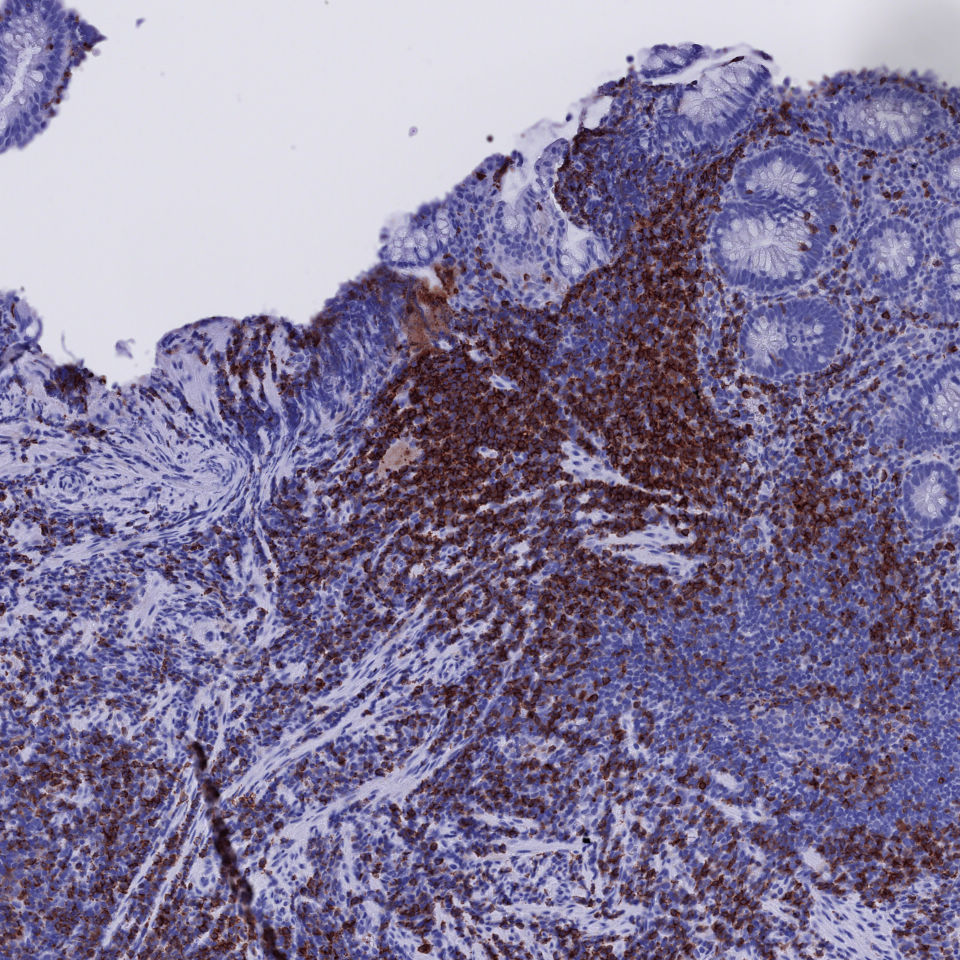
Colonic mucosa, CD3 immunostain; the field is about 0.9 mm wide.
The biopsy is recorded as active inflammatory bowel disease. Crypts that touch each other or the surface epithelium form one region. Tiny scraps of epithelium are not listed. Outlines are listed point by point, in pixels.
Epithelium makes up about 10% of the tissue, in 13 regions, 5 cut by the border.
Epithelium:
(61, 0) (5, 0) (0, 9) (0, 153) (24, 148) (52, 119) (70, 34)
(709, 52) (705, 46) (692, 40) (655, 43) (649, 47) (642, 61) (641, 71) (649, 78) (678, 75) (705, 61)
(758, 52) (711, 65) (673, 93) (672, 116) (701, 142) (703, 155) (747, 121) (761, 89) (774, 76)
(940, 111) (922, 92) (895, 83) (843, 93) (822, 115) (846, 141) (875, 150) (902, 150) (939, 125)
(454, 207) (446, 201) (428, 203) (402, 222) (385, 225) (379, 237) (384, 263) (410, 270) (431, 267) (455, 246) (464, 231)
(560, 134) (547, 143) (533, 163) (533, 181) (516, 197) (502, 199) (495, 205) (490, 216) (490, 237) (495, 256) (507, 266) (534, 269) (554, 259) (559, 273) (575, 283) (603, 252) (593, 235) (573, 242) (573, 226) (550, 199) (553, 179) (568, 145) (567, 137)
(792, 149) (745, 163) (736, 174) (741, 200) (726, 205) (713, 227) (711, 260) (734, 287) (774, 293) (806, 282) (842, 220) (842, 193) (810, 155)
(888, 219) (863, 236) (857, 260) (877, 289) (892, 293) (907, 286) (922, 268) (925, 243) (914, 226)
(953, 211) (940, 219) (934, 228) (933, 246) (939, 257) (939, 270) (928, 299) (929, 304) (941, 316) (957, 320) (959, 319) (959, 211)
(959, 147) (942, 153) (931, 165) (932, 176) (938, 188) (954, 201) (959, 201)
(841, 309) (829, 300) (806, 298) (755, 310) (740, 327) (741, 360) (766, 378) (824, 368) (843, 337)
(959, 359) (916, 386) (885, 425) (885, 436) (900, 449) (923, 454) (959, 442)
(930, 462) (916, 466) (906, 479) (902, 503) (913, 522) (936, 529) (959, 513) (959, 476) (944, 463)